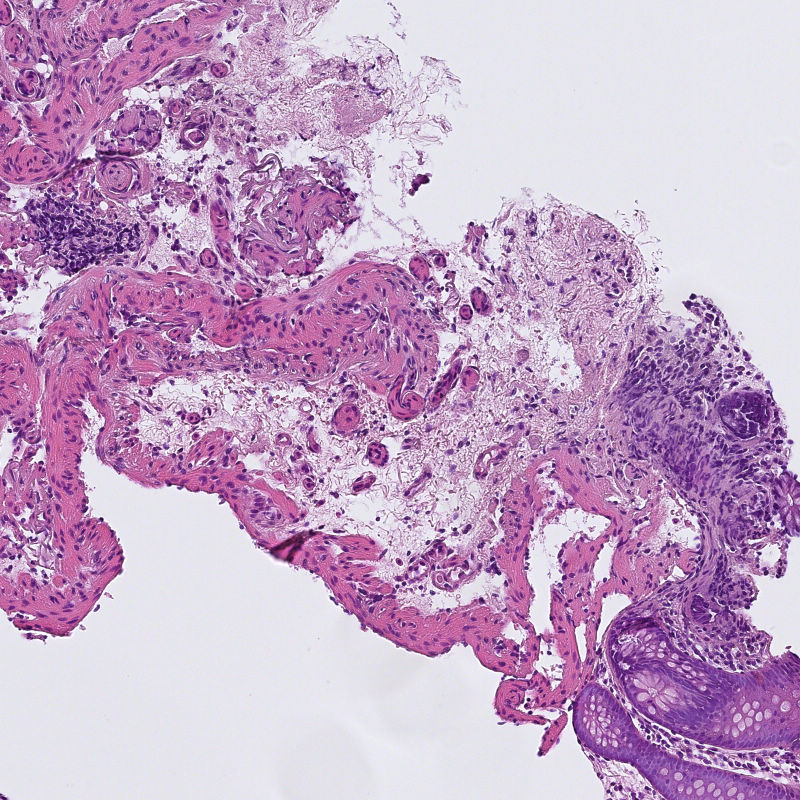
Colon biopsy, H&E, 10×.
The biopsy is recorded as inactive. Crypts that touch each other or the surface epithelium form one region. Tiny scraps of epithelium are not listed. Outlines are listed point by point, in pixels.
Epithelium makes up about 5% of the tissue, in 5 regions, 3 cut by the border.
Epithelium:
737,390 727,394 717,404 715,414 727,432 738,439 749,439 767,427 770,410 760,394
787,475 777,485 778,489 773,495 773,508 783,527 798,533 799,482 792,475
614,620 606,654 623,692 646,718 727,750 783,749 799,756 797,654 788,651 757,670 734,673 680,650 642,607 628,607
698,588 693,591 687,601 686,609 695,623 705,627 717,621 724,612 718,607 713,608 708,602 706,592
573,696 579,742 595,755 633,767 665,799 799,799 799,784 756,779 670,754 647,740 613,694 597,683 585,684